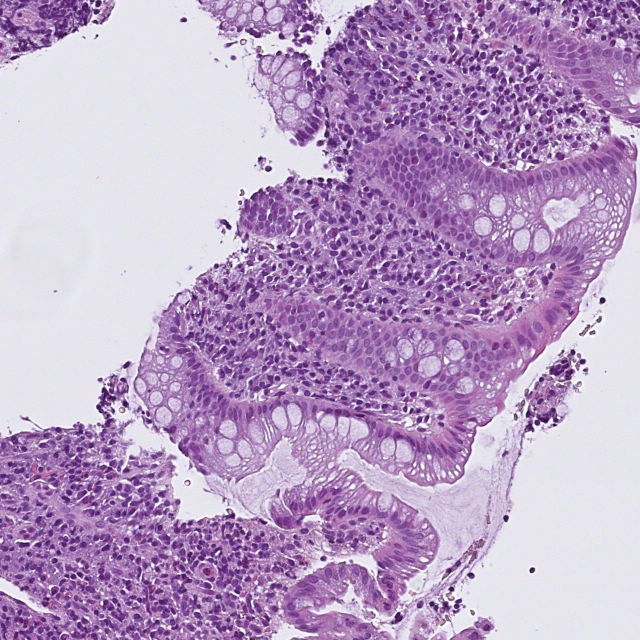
Colonic mucosa, H&E; the field is about 0.6 mm wide.
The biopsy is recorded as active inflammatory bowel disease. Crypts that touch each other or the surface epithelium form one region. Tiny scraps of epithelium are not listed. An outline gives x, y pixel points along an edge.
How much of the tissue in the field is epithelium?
About 35%.
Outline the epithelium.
197,0 229,28 257,38 277,32 280,40 290,37 296,47 310,44 306,32 316,33 323,21 309,10 310,0
259,53 257,72 269,81 265,95 277,126 292,135 292,145 304,147 323,127 329,108 327,88 300,53
498,17 497,29 504,37 541,54 594,103 625,125 639,128 639,103 630,100 639,91 639,50 583,40 522,14
628,139 614,136 574,158 510,172 428,135 392,135 356,148 359,170 447,239 505,266 557,269 546,296 505,329 379,323 306,297 273,304 280,324 297,339 437,401 446,416 437,433 416,434 360,407 298,396 236,401 192,347 185,307 167,310 133,383 157,430 202,471 228,483 264,468 286,439 307,471 302,482 272,498 268,510 277,525 291,528 318,515 328,529 359,519 387,527 387,540 374,554 375,575 357,564 332,563 291,588 285,615 308,634 291,639 388,638 352,614 319,611 342,603 351,585 366,606 390,614 406,582 434,560 441,540 418,510 372,489 338,457 350,449 422,487 463,476 477,428 503,410 510,384 561,337 604,263 621,248 629,222 618,209 631,209 638,152; excluding 577,204 579,208 577,216 552,231 544,219 544,208 550,200 558,201 568,199
244,202 239,225 265,239 278,239 294,231 294,208 277,189 261,189
491,617 479,617 472,626 463,629 449,639 442,634 437,634 429,639 418,632 410,639 485,639 486,635 495,629